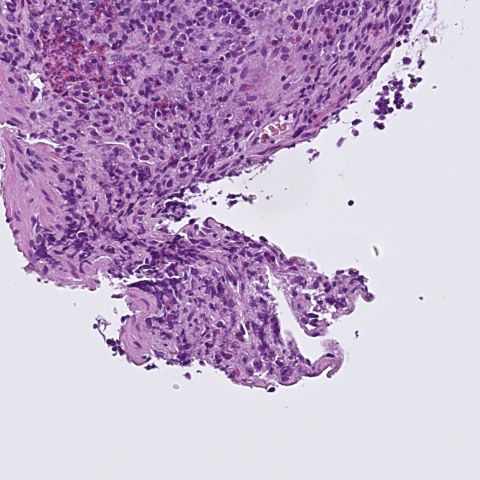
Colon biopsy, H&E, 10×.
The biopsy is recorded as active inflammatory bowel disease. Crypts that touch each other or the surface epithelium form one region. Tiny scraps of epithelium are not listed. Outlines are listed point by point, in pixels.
There is no epithelium in this field.